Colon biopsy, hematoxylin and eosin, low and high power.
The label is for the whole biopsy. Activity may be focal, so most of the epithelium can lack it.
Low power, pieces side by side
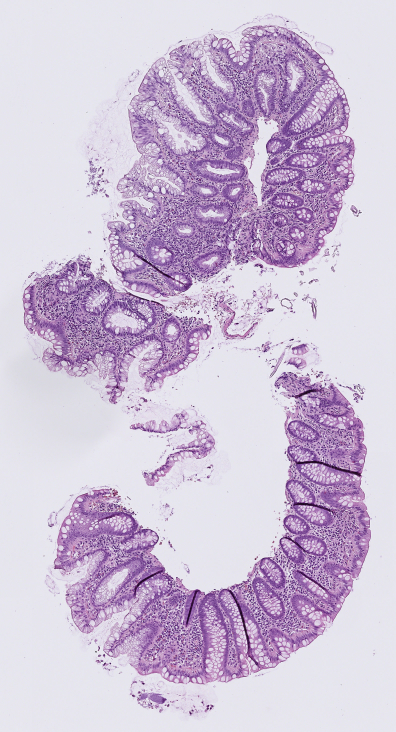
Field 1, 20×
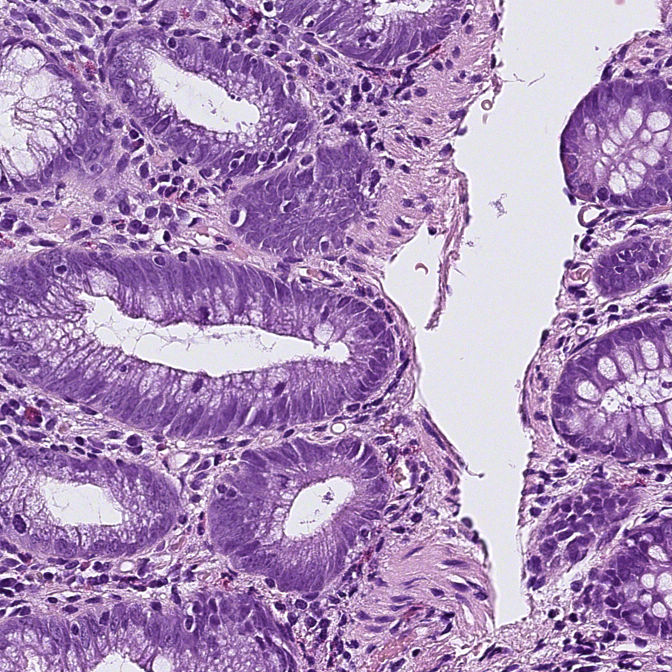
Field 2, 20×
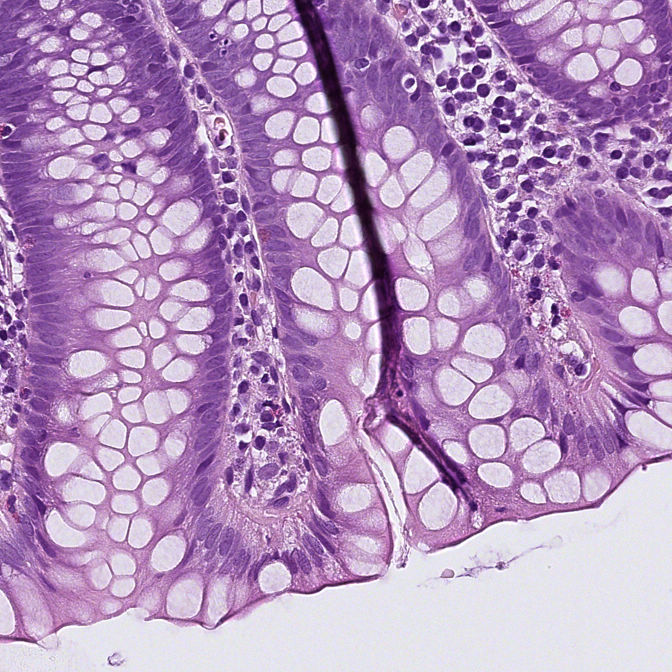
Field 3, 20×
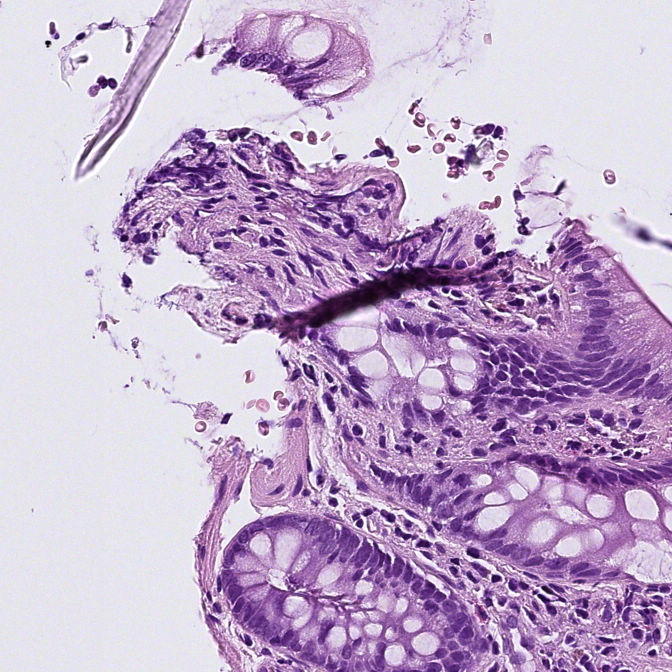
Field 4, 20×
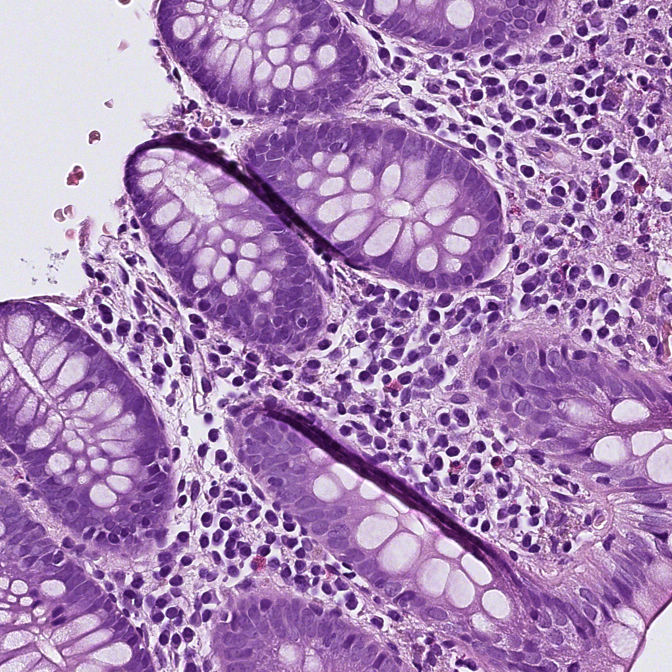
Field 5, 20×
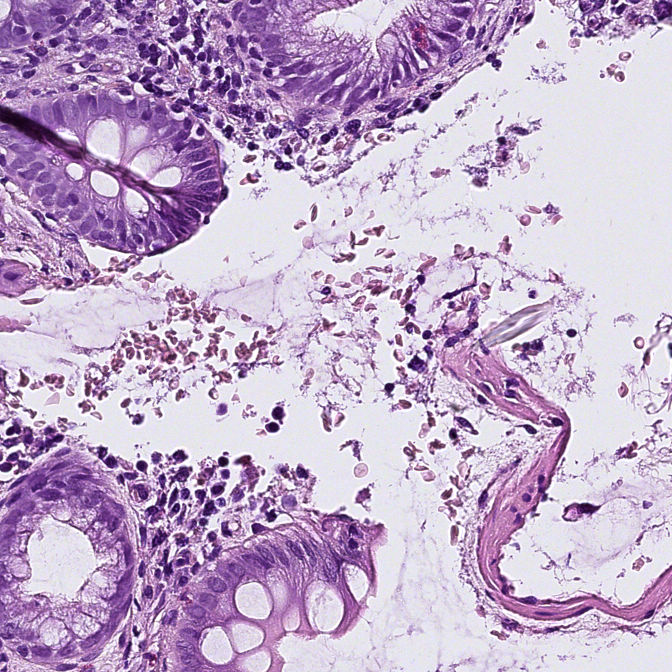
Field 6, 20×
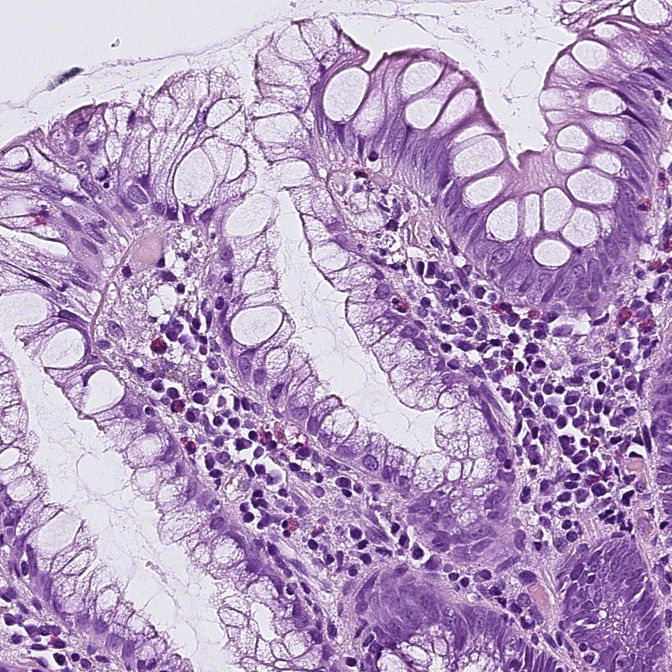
Colonic mucosa without active inflammation.